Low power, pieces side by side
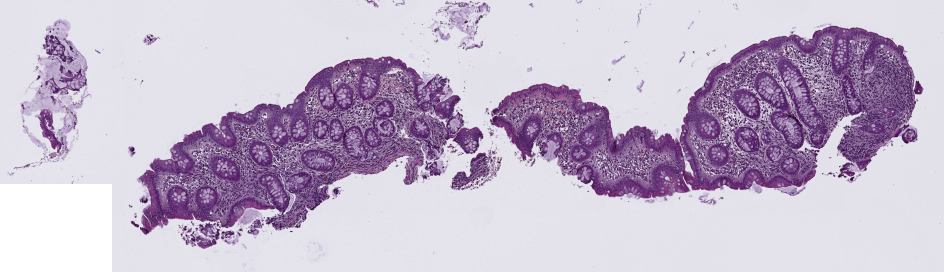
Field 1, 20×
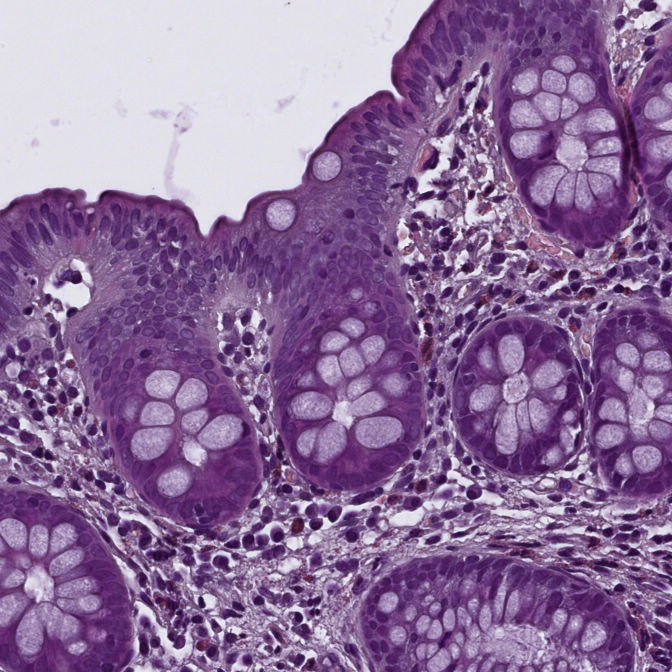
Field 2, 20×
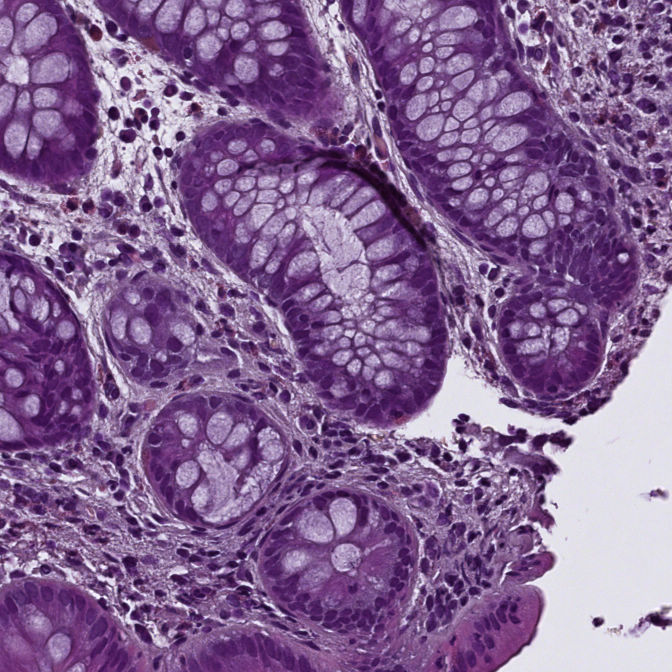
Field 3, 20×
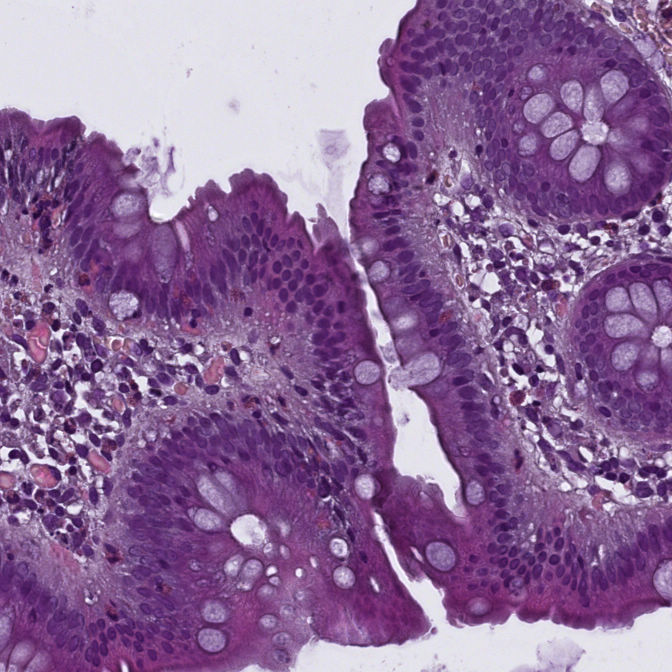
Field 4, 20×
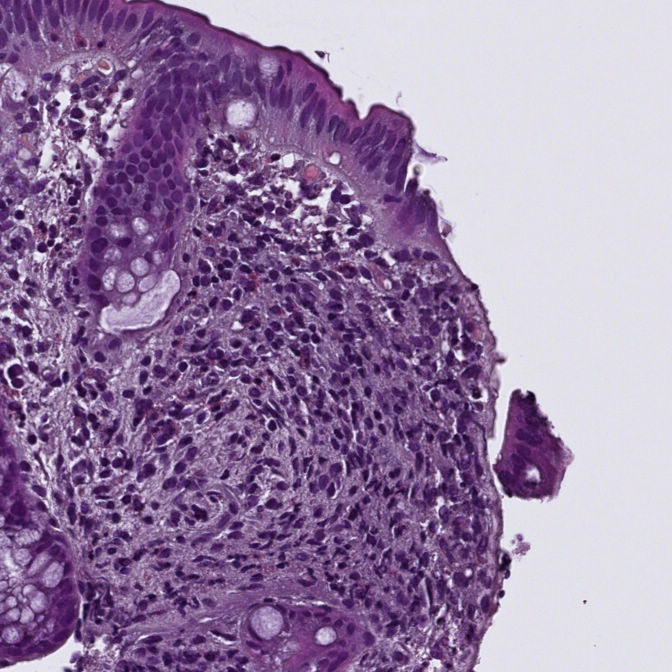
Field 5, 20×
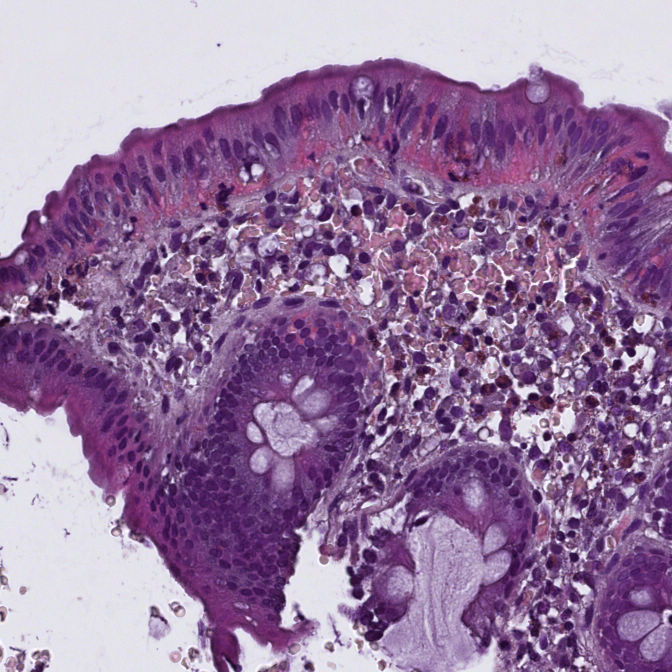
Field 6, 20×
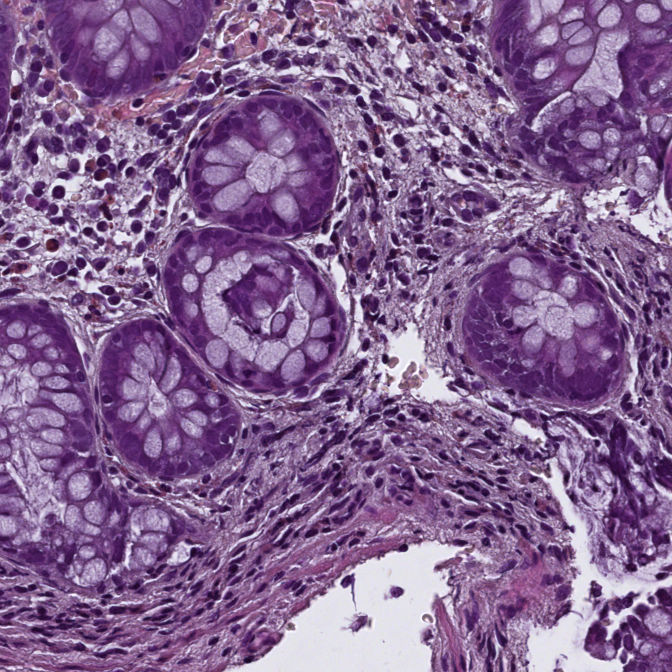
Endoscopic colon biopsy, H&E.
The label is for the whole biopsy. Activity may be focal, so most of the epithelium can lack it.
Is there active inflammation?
No active colitis: no neutrophils within the epithelium.